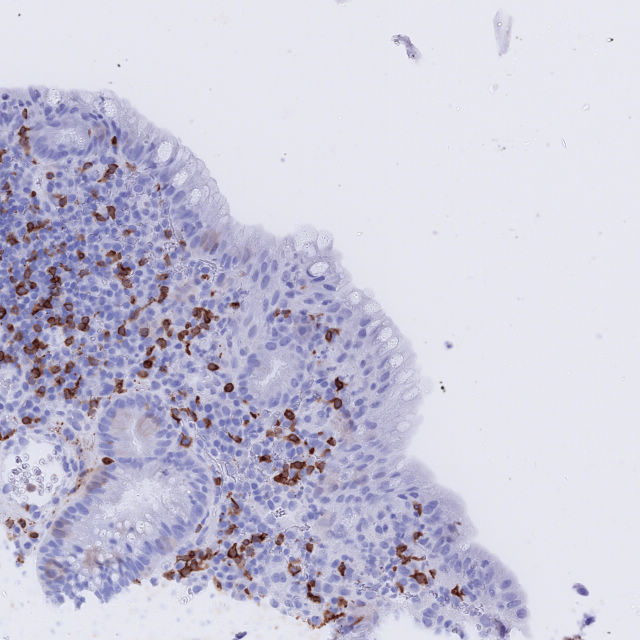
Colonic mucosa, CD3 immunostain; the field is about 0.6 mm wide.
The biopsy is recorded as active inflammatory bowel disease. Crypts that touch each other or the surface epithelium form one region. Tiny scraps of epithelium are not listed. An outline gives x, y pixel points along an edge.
Epithelium makes up about 40% of the tissue, in 3 regions, 1 cut by the border.
Epithelium:
0,87 0,132 18,131 24,146 47,163 107,152 122,157 164,198 190,249 244,280 257,304 281,286 311,289 320,315 354,338 363,387 370,393 361,427 329,473 329,501 319,527 323,536 343,536 373,507 408,509 423,522 419,547 441,574 455,581 463,598 526,623 527,596 516,576 473,540 475,528 460,500 407,457 415,400 423,397 416,355 373,297 352,284 333,240 322,242 319,232 308,227 276,236 259,225 241,224 205,163 111,90 89,97 79,89
298,330 275,325 246,358 237,377 237,390 248,407 285,407 300,389 312,345
149,393 118,397 103,411 92,473 38,549 37,574 54,605 68,598 80,607 84,590 107,603 140,584 208,509 208,469; excluding 155,486 153,490 154,500 152,502 150,502 145,496 133,509 121,510 117,508 117,506 124,500 124,494 127,491 132,489 138,493 140,492 143,487 144,480 147,480